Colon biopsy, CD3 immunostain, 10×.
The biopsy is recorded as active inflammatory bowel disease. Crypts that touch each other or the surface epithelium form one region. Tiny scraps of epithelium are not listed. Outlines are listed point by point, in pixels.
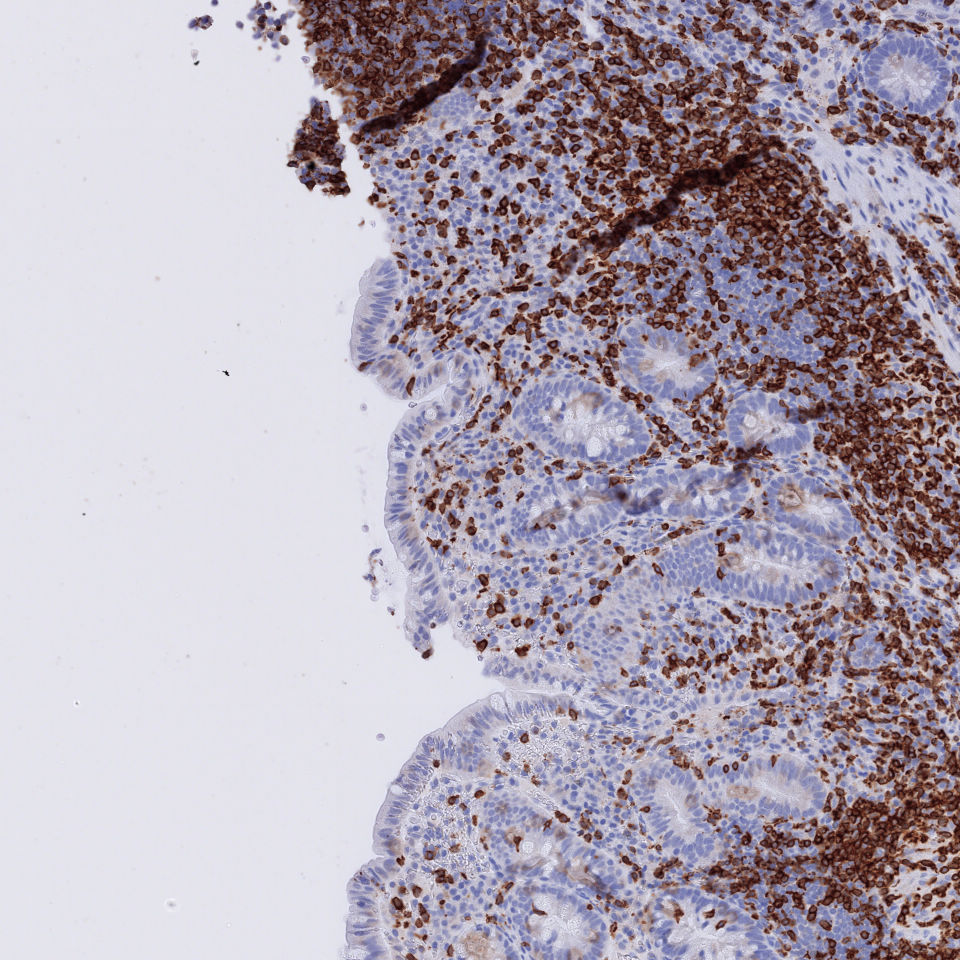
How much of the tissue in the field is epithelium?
About 25%.
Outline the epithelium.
477,94 470,90 462,90 445,97 434,110 433,117 445,126 460,124 474,112 478,105
787,0 801,7 801,17 809,28 821,32 827,31 835,24 831,8 822,0
877,47 865,65 865,75 883,101 919,114 932,112 946,102 951,69 939,49 908,36
379,257 359,283 348,351 359,374 374,378 384,394 411,406 386,450 383,526 407,572 402,623 405,638 422,657 429,658 435,652 431,631 450,623 453,610 437,562 417,524 414,467 426,442 463,410 475,387 477,370 466,356 456,353 424,370 411,371 385,346 385,331 400,307 401,274 392,258
515,410 521,430 560,457 616,464 636,459 650,444 640,417 590,381 545,380
632,323 618,347 622,368 640,389 662,402 682,405 700,401 715,388 711,359 672,321 649,317
843,496 813,476 785,472 766,487 762,512 765,520 789,533 739,523 692,535 632,568 606,608 574,636 589,677 505,653 488,660 483,675 507,689 468,705 425,735 386,791 372,828 376,856 346,885 345,959 391,959 382,935 380,900 404,864 406,820 436,774 490,777 494,738 501,730 545,719 600,723 627,707 677,720 706,707 751,703 771,693 769,688 724,692 685,703 650,689 627,688 618,676 637,648 638,613 648,602 692,594 794,609 837,595 847,566 835,547 858,532 858,519
750,487 741,469 715,467 661,469 634,481 574,475 527,493 511,510 508,529 518,544 546,548 598,534 621,513 721,518 743,506
726,417 733,446 760,457 789,456 804,451 812,441 810,422 800,410 765,394 738,401
829,792 815,767 780,753 710,767 701,779 678,764 654,760 640,765 631,783 637,809 653,838 695,863 710,859 718,848 705,798 742,817 806,822 825,809
487,795 479,812 483,840 508,873 527,880 510,907 525,948 538,959 601,958 608,948 607,924 591,905 561,887 613,898 621,888 613,861 526,798 505,792
647,908 663,959 782,959 749,916 698,890 666,886
453,951 455,959 521,959 512,943 488,925 472,927 458,940